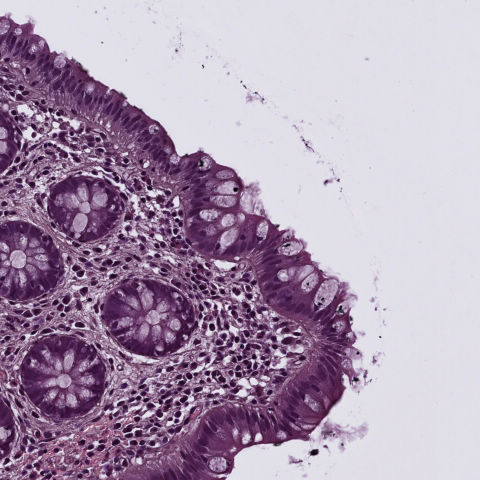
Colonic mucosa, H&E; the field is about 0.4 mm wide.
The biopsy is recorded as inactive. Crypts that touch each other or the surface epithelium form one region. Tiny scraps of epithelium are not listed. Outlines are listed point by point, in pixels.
Epithelium makes up about 50% of the tissue, in 7 regions, 4 cut by the border.
Epithelium:
0,111 0,175 11,164 20,146 16,127 7,114
0,16 0,65 18,70 42,96 93,123 181,201 193,247 210,260 246,262 268,305 311,341 308,361 270,404 217,407 160,454 107,479 222,479 245,449 306,439 354,374 357,337 342,285 325,299 333,279 301,240 245,206 235,170 201,151 180,154 158,121 53,51 30,25
1,223 0,295 26,302 53,290 64,275 54,240 25,221
69,177 50,191 48,211 55,224 69,238 85,244 111,235 124,210 117,190 100,178
54,335 38,340 19,370 31,402 46,416 65,421 83,416 96,406 104,394 108,373 102,356 92,346 72,335
116,288 107,297 102,320 120,346 158,360 172,355 191,338 197,326 196,313 182,293 149,279 136,279
0,396 0,462 12,450 17,435 13,413